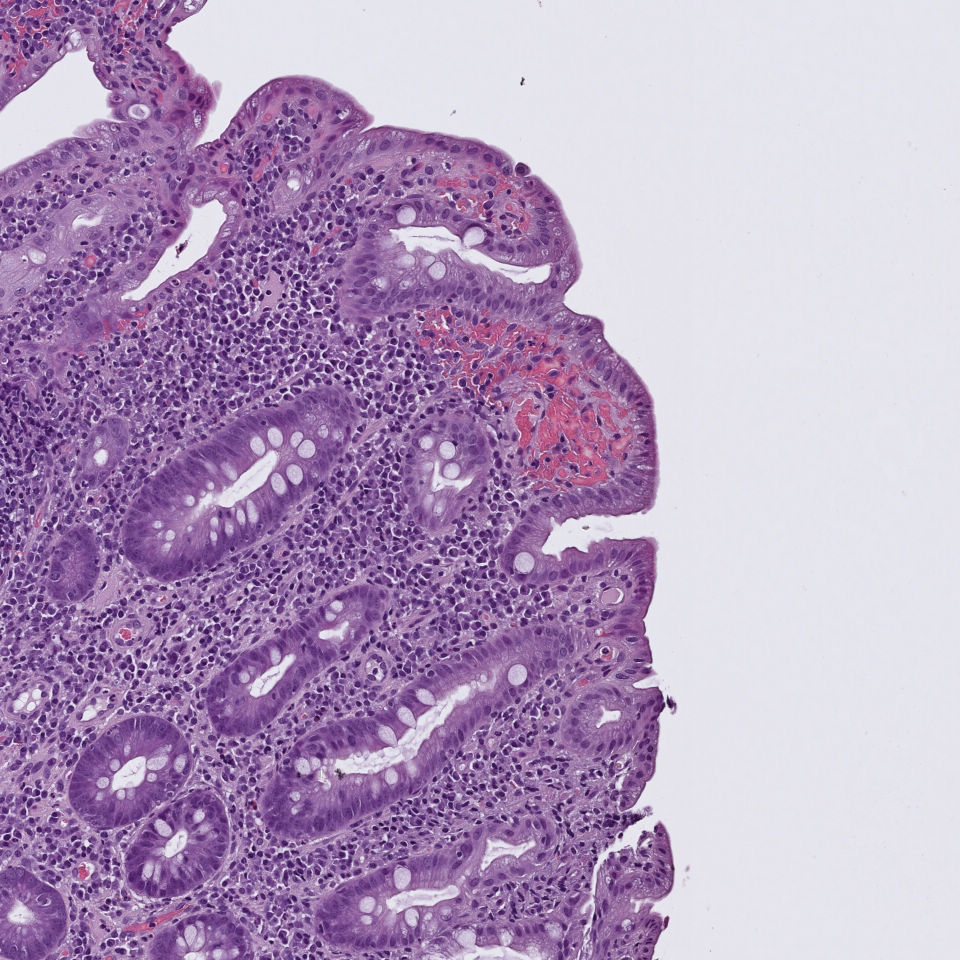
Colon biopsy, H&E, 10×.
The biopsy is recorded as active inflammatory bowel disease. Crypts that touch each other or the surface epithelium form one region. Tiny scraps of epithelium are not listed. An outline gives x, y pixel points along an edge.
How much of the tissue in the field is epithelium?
About 40%.
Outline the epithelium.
1,77 0,112 68,53 83,49 94,76 109,92 111,117 97,120 75,137 59,140 0,172 0,198 71,165 97,166 118,153 148,150 168,173 160,221 148,247 70,314 66,337 78,346 150,314 189,280 203,274 231,245 248,214 242,186 222,174 224,155 284,97 310,99 322,113 325,131 313,151 276,179 271,199 278,208 302,202 350,167 409,155 471,163 505,178 528,208 526,233 514,240 503,239 477,215 459,210 447,199 414,195 390,204 363,231 346,270 342,299 351,321 373,323 409,305 469,309 521,323 566,351 582,371 623,404 631,421 631,438 621,467 596,484 576,484 536,501 506,541 500,563 514,580 527,584 554,584 603,570 619,570 631,577 630,593 616,606 603,634 624,645 629,658 612,680 591,688 571,705 562,739 571,752 584,759 626,756 627,772 617,804 624,811 632,808 655,773 660,716 666,706 658,688 639,686 653,673 645,618 657,580 655,545 643,537 592,541 584,550 573,546 555,554 542,549 554,527 569,519 616,518 652,504 659,481 657,424 645,384 608,342 602,322 565,303 578,277 580,258 553,191 527,165 477,139 390,125 372,127 371,117 352,98 307,76 281,77 261,87 217,139 199,144 216,104 215,95 168,45 175,25 198,13 208,0 182,0 153,43 175,73 174,84 165,95 108,73 98,51 100,36 88,23 65,28 35,57; excluding 395,232 409,228 442,227 457,238 465,251 474,250 501,264 524,269 533,269 547,265 549,268 548,275 541,282 518,282 499,272 493,271 482,264 474,263 463,258 453,249 442,249 437,252 432,252 417,247 413,250 409,250 403,242 396,240; excluding 217,201 226,218 208,253 144,297 126,297 127,293 136,290 149,277 166,250 179,239 188,225 193,209
141,194 130,187 109,187 53,213 0,266 0,311 61,261 81,255 89,243 116,237 141,210
118,418 100,423 86,437 78,453 76,477 89,487 102,484 124,458 130,436 127,426
359,402 340,388 318,387 277,409 246,415 181,453 129,509 122,533 125,556 168,583 205,572 252,545 316,488 345,452 360,417; excluding 276,455 276,462 267,479 259,488 248,496 237,501 231,506 222,506 215,503 210,503 207,505 203,504 203,501 208,496 215,498 220,496 224,491 234,485 243,474 270,452 273,452
468,418 432,419 403,450 408,509 417,523 432,532 447,526 469,506 488,478 487,438 482,427
86,526 71,530 57,546 47,589 59,602 78,602 98,582 102,560 94,535
383,591 360,584 331,595 243,653 204,692 215,728 246,737 272,722 314,676 359,645 380,620; excluding 293,657 292,662 271,689 264,694 258,696 254,696 251,694 252,685 258,678 273,667 280,665 286,657
600,635 559,624 509,629 434,665 373,716 329,723 283,761 262,801 265,824 292,840 317,839 416,794 480,726; excluding 469,689 467,696 454,703 443,722 431,731 412,757 384,766 377,771 345,772 335,765 337,760 345,761 396,747 399,742 417,726 420,717 436,708 461,687 466,686
176,727 146,714 112,722 82,754 69,782 77,815 92,827 116,829 171,798 195,763; excluding 143,758 145,760 145,769 140,783 114,789 113,781 115,775 128,762 136,758
10,867 0,873 0,956 43,959 64,938 68,910 58,890 22,868
219,799 196,791 147,823 125,858 126,880 135,892 153,899 176,897 222,866 230,827
673,851 659,823 652,858 642,870 625,870 631,849 614,850 602,861 595,888 581,889 547,917 481,923 481,892 539,869 557,837 544,817 488,822 452,848 346,883 318,905 315,926 333,947 356,953 413,948 414,959 459,955 467,950 465,934 477,948 523,955 534,950 539,959 655,959 664,922 653,907 673,887; excluding 387,905 387,901 389,899 400,894 405,894 417,890 446,890 451,895 450,898 440,900 433,905 413,904 408,898 404,901 404,908 400,911 391,909; excluding 485,860 485,857 488,853 490,841 503,842 510,845 513,848 517,848 521,845 524,846 523,853 518,856 511,853 507,853 496,857 490,862 487,862
248,932 219,913 185,918 159,933 149,949 150,959 252,959